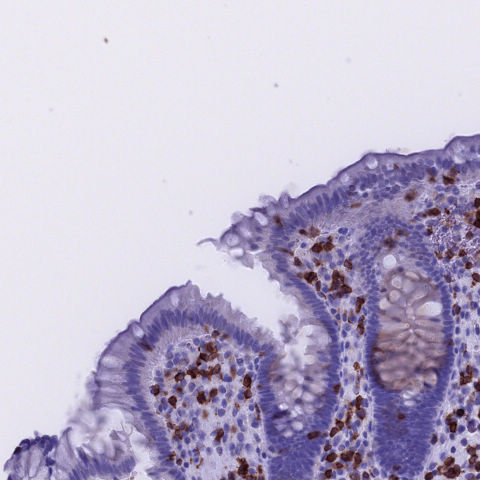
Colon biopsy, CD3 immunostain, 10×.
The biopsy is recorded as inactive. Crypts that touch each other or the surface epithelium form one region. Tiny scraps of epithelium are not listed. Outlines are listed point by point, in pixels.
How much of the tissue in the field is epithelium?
About 60%.
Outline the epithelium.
479,134 416,154 371,152 327,183 242,217 220,242 238,258 258,261 297,308 283,323 290,349 224,298 189,283 174,287 108,344 63,433 15,450 7,479 122,479 141,463 140,451 150,461 149,479 188,479 148,383 164,349 203,333 255,361 269,479 313,479 337,410 342,348 336,322 293,254 303,238 343,221 359,223 350,260 367,307 375,453 386,471 417,476 436,439 455,351 449,284 437,250 411,218 428,183 479,179